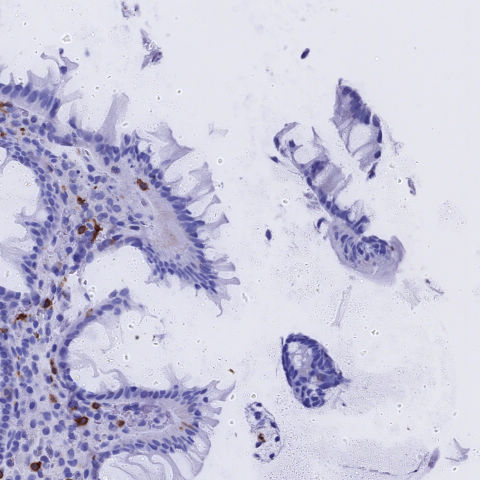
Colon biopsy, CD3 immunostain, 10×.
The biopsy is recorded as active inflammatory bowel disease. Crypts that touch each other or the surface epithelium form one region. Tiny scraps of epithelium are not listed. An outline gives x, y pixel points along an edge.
Epithelium:
0,60 1,98 41,117 45,136 54,145 86,149 118,176 135,177 151,201 159,226 156,236 114,234 98,244 96,253 114,254 129,246 140,252 149,268 145,284 170,288 176,281 181,290 192,288 197,295 203,293 218,307 228,301 228,286 239,285 239,278 226,276 236,271 228,255 209,256 215,249 211,241 218,239 220,228 230,223 224,212 216,219 209,216 211,207 221,203 207,163 191,169 188,174 194,183 188,190 180,186 184,179 181,173 168,173 194,149 180,144 166,122 143,132 135,128 119,131 117,125 124,119 129,102 125,95 112,97 99,127 84,126 84,111 79,112 75,102 82,94 64,93 71,73 78,67 67,57 56,71 49,68 44,76 28,70 25,82 17,82 13,73 7,82 2,81 6,66
341,84 336,91 332,121 348,153 358,156 358,166 372,180 382,158 383,129 358,92
0,132 0,148 4,150 0,173 14,161 31,172 38,189 34,211 27,214 24,207 15,217 15,223 25,231 20,237 12,236 0,245 1,258 16,271 24,286 23,290 0,283 0,298 29,306 40,298 42,264 62,219 62,203 58,184 50,168
280,132 275,138 276,147 303,176 314,197 335,219 327,225 325,238 340,264 365,279 389,281 399,271 403,260 402,245 396,239 385,240 367,234 373,216 367,214 357,200 351,204 343,204 339,200 351,178 343,172 341,164 333,161 318,135 314,135 311,141 316,151 314,158 300,161 297,154 301,146 293,139 286,139 285,133
0,340 0,463 3,459 8,435 15,419 16,392 15,368 7,346
115,288 90,308 62,339 57,352 57,368 63,385 71,396 82,402 138,401 163,406 173,414 174,421 160,431 125,439 99,453 91,464 89,479 111,479 111,472 104,470 106,464 124,475 117,475 116,479 194,479 204,467 207,448 212,446 211,437 220,423 218,417 222,407 213,403 225,402 233,387 221,389 217,386 218,380 202,386 188,386 186,383 191,377 186,374 179,378 171,363 161,369 168,381 165,388 136,384 117,368 108,371 113,380 102,379 95,390 80,384 77,374 72,375 74,370 96,366 91,358 73,347 82,337 92,341 97,338 95,323 104,328 111,348 114,345 111,332 115,328 119,329 123,340 120,319 124,312 136,311 142,319 150,314 145,304 134,300 128,286
293,333 282,345 282,367 294,397 308,407 323,404 333,391 351,382 322,345 310,337
Epithelium makes up about 55% of the tissue, in 7 regions, 4 cut by the border.